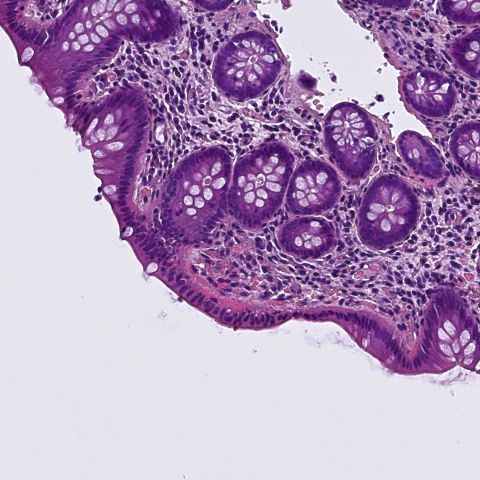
Colon biopsy, H&E, 10×.
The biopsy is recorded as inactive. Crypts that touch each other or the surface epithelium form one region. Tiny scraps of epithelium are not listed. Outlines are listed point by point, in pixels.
Epithelium makes up about 50% of the tissue, in 9 regions, 4 cut by the border.
Epithelium:
0,0 0,25 18,60 92,155 100,191 122,239 144,272 181,302 235,330 269,330 290,320 331,322 397,374 441,374 454,368 479,374 479,325 451,289 440,290 429,303 414,338 367,310 235,300 215,292 197,274 191,251 223,222 257,229 283,203 295,215 279,235 284,250 309,261 328,253 336,233 322,214 335,205 342,185 324,161 296,163 284,145 268,143 234,164 224,150 208,147 179,164 151,206 138,205 138,173 152,126 145,95 138,87 123,88 90,100 86,84 125,42 154,45 182,30 166,2 74,0 60,17 42,22 31,15 30,0
261,31 235,35 218,54 213,78 226,96 238,101 260,96 276,81 284,57 273,39
342,102 325,118 324,146 342,173 356,180 365,176 373,166 379,137 365,109 352,102
410,72 400,84 400,95 405,105 417,114 429,118 446,117 455,106 458,97 451,81 444,75 428,69 416,69
440,0 441,11 449,19 466,25 479,24 479,0
472,121 455,131 451,137 450,152 458,166 479,181 479,122
478,28 458,38 453,44 451,54 461,70 479,80
393,175 383,175 372,183 358,213 359,235 378,250 405,239 416,226 421,211 413,189
398,138 398,152 407,166 416,175 430,180 439,178 444,163 437,148 426,136 415,130 406,130